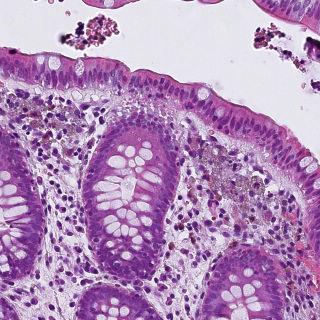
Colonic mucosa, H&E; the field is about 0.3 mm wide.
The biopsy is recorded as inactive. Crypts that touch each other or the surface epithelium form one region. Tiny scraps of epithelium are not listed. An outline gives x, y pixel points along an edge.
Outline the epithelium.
(0, 126) (0, 277) (15, 281) (34, 268) (46, 217) (21, 145)
(0, 48) (0, 80) (51, 92) (112, 92) (130, 102) (108, 126) (83, 184) (87, 235) (103, 269) (124, 279) (141, 278) (156, 268) (162, 255) (165, 218) (181, 167) (179, 146) (159, 110) (193, 114) (213, 130) (252, 147) (292, 182) (305, 205) (308, 243) (319, 266) (319, 162) (290, 130) (202, 82) (131, 70) (105, 57)
(252, 0) (274, 18) (305, 27) (319, 36) (319, 0)
(278, 261) (256, 247) (228, 254) (214, 268) (199, 319) (232, 319) (236, 310) (244, 310) (247, 319) (285, 319)
(77, 310) (77, 319) (163, 319) (139, 294) (110, 285) (89, 289)
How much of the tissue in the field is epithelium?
About 50%.